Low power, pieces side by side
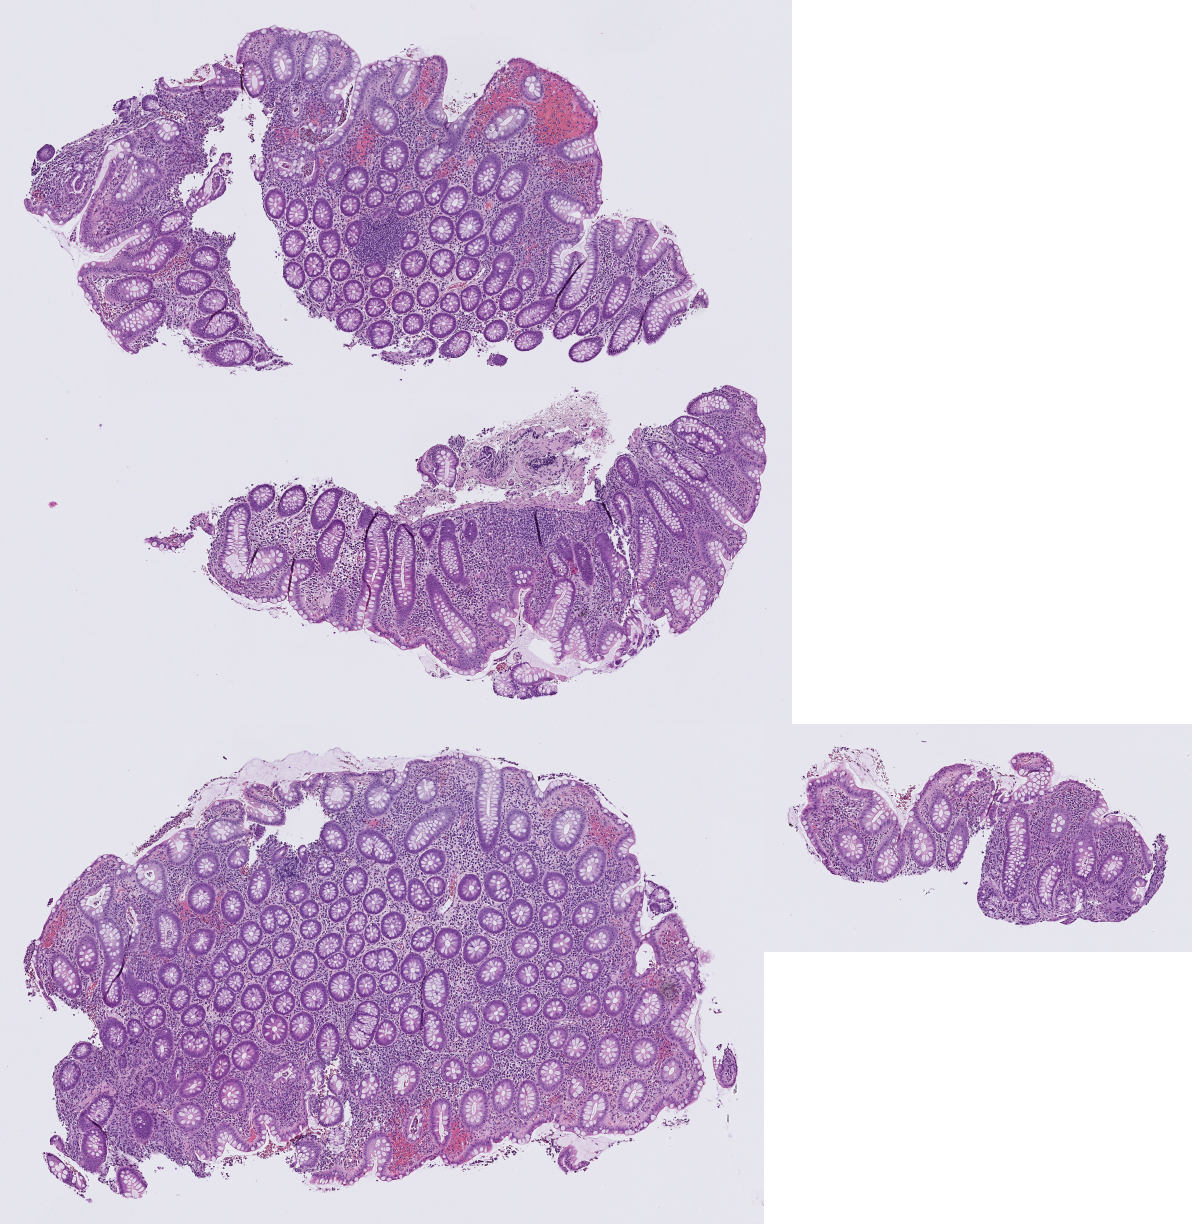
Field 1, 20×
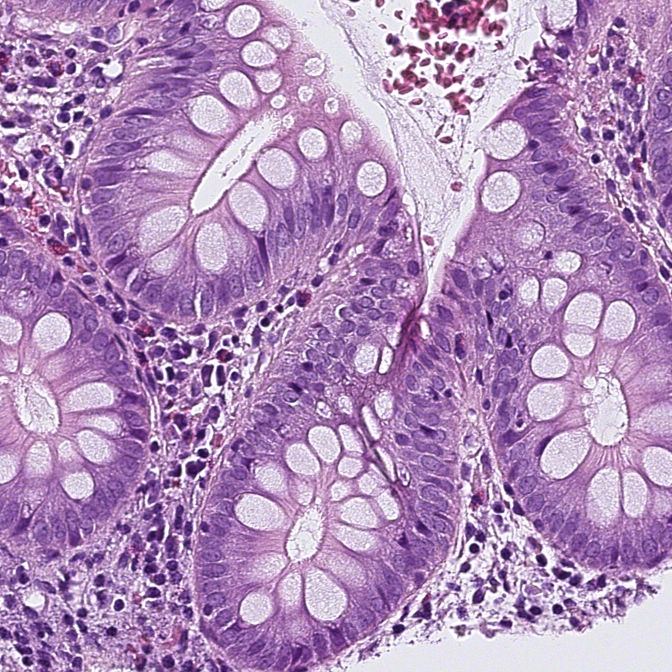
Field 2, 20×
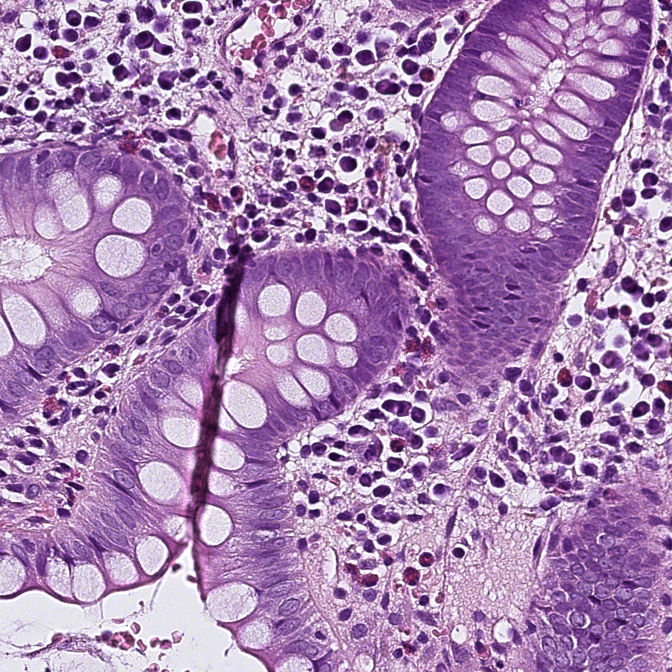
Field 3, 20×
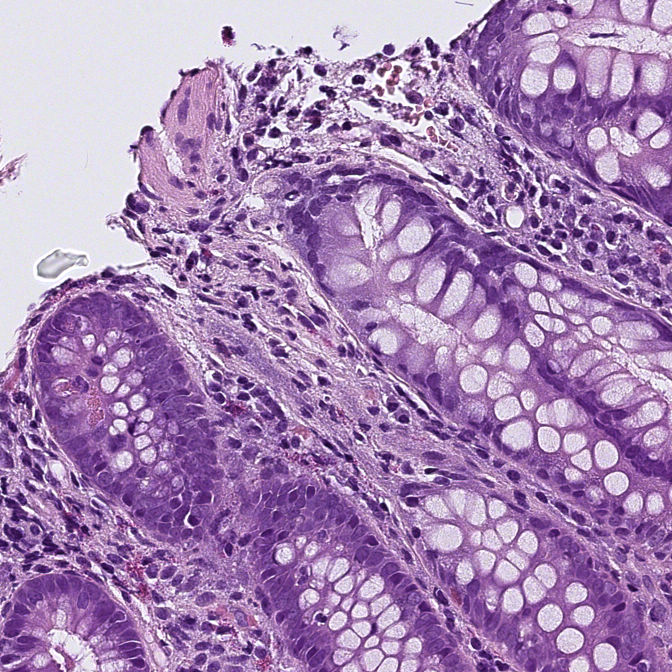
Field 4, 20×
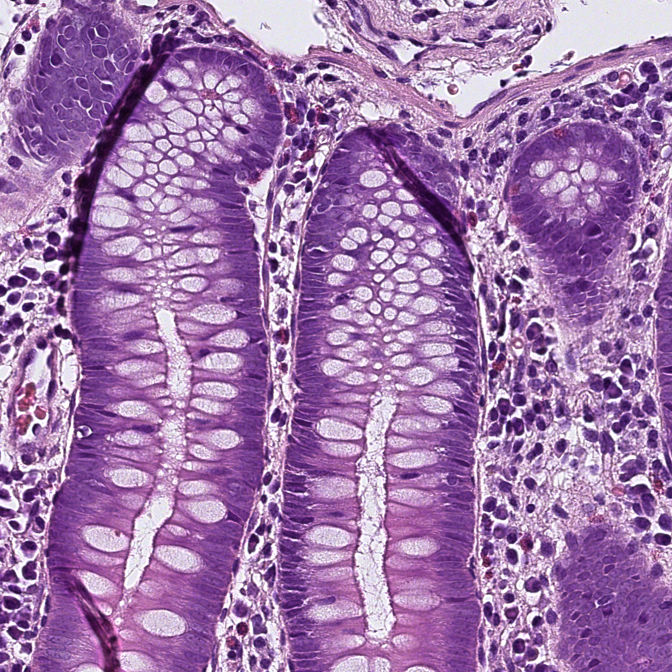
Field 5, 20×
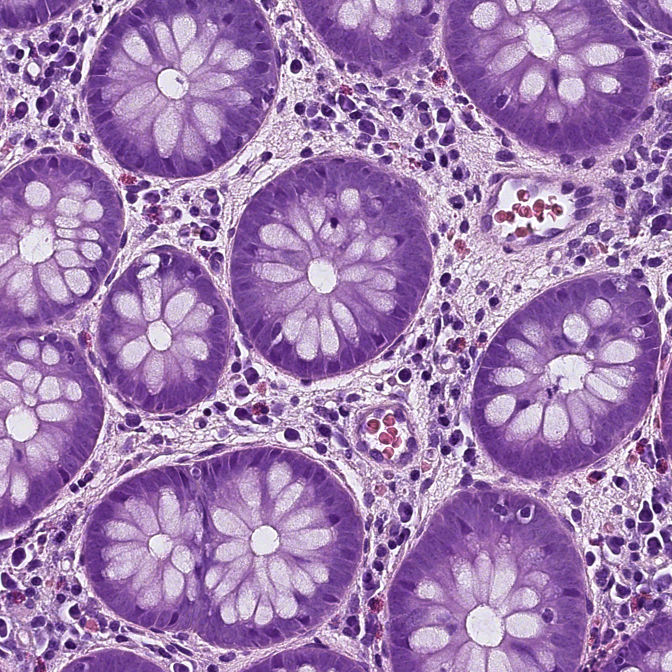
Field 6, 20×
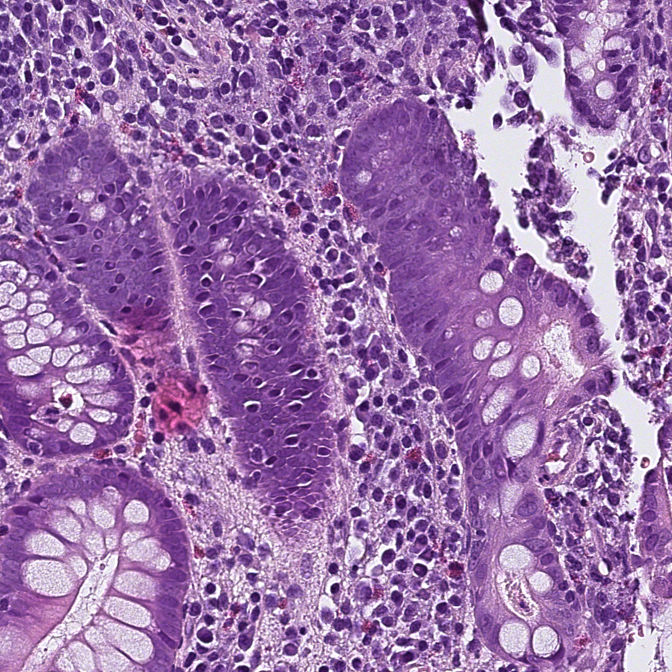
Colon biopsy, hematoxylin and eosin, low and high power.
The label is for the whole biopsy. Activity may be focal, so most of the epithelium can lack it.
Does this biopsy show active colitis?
Colonic mucosa with active inflammation (intraepithelial neutrophils), in inflammatory bowel disease.